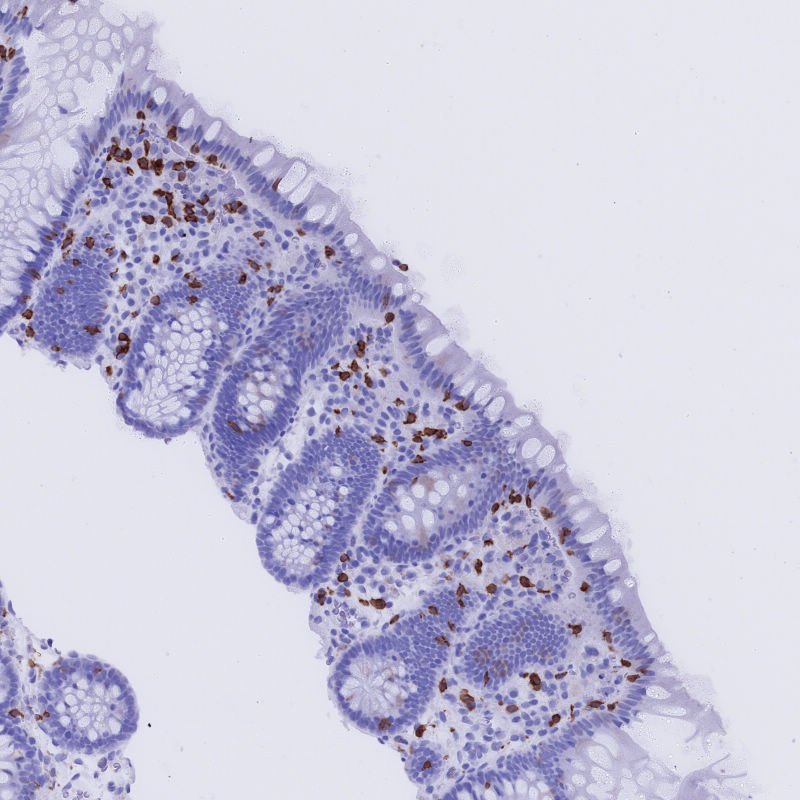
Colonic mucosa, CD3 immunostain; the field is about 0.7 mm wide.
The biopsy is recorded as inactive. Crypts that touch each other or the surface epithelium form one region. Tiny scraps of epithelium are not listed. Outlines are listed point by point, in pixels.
Epithelium makes up about 65% of the tissue, in 8 regions, 2 cut by the border.
Epithelium:
0,0 9,59 0,97 0,330 32,299 111,137 129,121 157,123 172,142 230,173 278,221 319,242 327,261 322,279 277,307 220,389 212,448 226,497 249,503 308,378 362,319 390,324 409,378 455,409 462,429 383,488 362,526 366,547 392,564 426,563 478,534 502,508 533,508 575,570 572,600 503,608 468,639 455,673 478,692 497,693 566,664 588,638 627,670 614,702 498,758 438,799 618,799 633,788 643,799 721,799 725,769 713,762 682,776 629,732 641,715 672,716 693,726 687,742 700,738 707,753 718,728 668,658 610,516 572,478 559,440 454,341 434,348 448,328 316,166 240,134 153,66 151,24 114,24 102,0; excluding 59,138 65,145 73,149 77,157 71,166 65,166 58,163 54,157 56,150 53,143; excluding 102,67 114,79 114,88 105,97 103,109 90,119 82,121 81,117 85,113 85,109 80,106 81,98 77,91 77,84 80,81 93,84 96,69
100,220 74,241 53,271 34,309 35,340 59,357 88,359 104,341 116,269 115,232
247,265 211,264 152,300 116,398 119,414 138,432 170,441 198,423 258,292
365,426 311,439 273,482 256,546 278,582 316,590 349,545 383,465 379,440
475,589 437,587 391,627 345,652 330,680 342,715 374,735 397,734 421,719 436,696 453,640 479,607
0,649 0,799 36,799 45,784 33,740 3,716 20,700 20,677
47,672 38,704 48,733 61,748 100,755 127,741 137,729 135,696 116,669 101,661 62,659
422,738 409,748 407,764 409,777 420,788 429,785 438,777 444,762 444,755 439,746